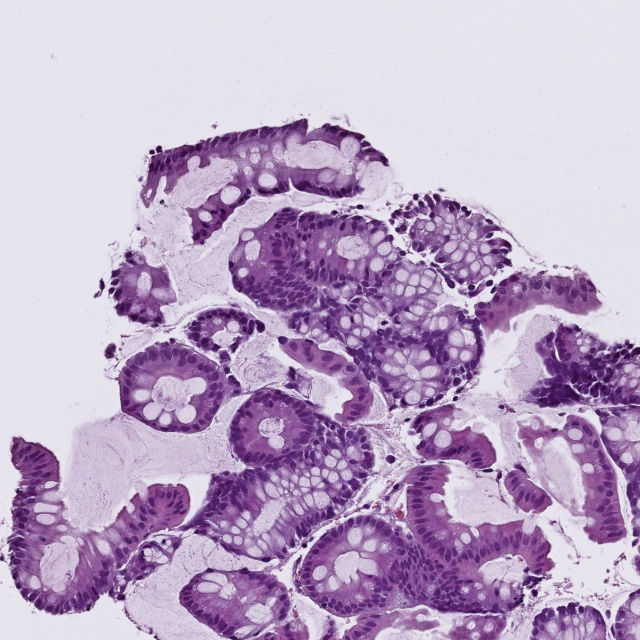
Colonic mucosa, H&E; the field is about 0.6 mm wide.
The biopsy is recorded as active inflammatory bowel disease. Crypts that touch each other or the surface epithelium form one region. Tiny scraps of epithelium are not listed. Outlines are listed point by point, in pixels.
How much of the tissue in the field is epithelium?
About 65%.
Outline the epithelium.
(387, 161) (359, 133) (330, 124) (310, 129) (307, 120) (282, 126) (231, 132) (174, 149) (158, 146) (150, 158) (140, 196) (147, 207) (160, 188) (170, 192) (192, 166) (202, 170) (214, 159) (231, 163) (232, 179) (189, 211) (192, 238) (200, 244) (253, 196) (268, 198) (298, 190) (347, 199) (363, 191) (363, 167) (385, 165); excluding (285, 155) (293, 143) (302, 148) (312, 143) (323, 143) (339, 152) (345, 148) (352, 151) (349, 171) (331, 166) (305, 168) (290, 165) (285, 160)
(13, 439) (11, 460) (21, 482) (13, 502) (11, 576) (38, 609) (76, 614) (104, 594) (124, 601) (129, 583) (153, 573) (182, 544) (171, 530) (193, 530) (231, 554) (264, 564) (286, 561) (305, 537) (352, 503) (370, 475) (374, 448) (357, 424) (374, 399) (363, 375) (373, 374) (402, 407) (428, 409) (409, 433) (418, 437) (418, 453) (432, 463) (414, 467) (404, 479) (407, 523) (419, 544) (372, 515) (325, 533) (303, 561) (304, 593) (327, 612) (358, 621) (341, 636) (331, 622) (317, 639) (376, 639) (394, 625) (423, 632) (437, 625) (419, 620) (431, 611) (453, 617) (451, 639) (499, 639) (526, 589) (553, 568) (552, 548) (539, 527) (523, 520) (472, 526) (452, 518) (444, 500) (450, 472) (441, 462) (460, 461) (488, 473) (497, 453) (485, 435) (454, 426) (461, 412) (456, 405) (432, 406) (474, 378) (486, 338) (536, 306) (583, 315) (600, 306) (599, 292) (582, 273) (516, 273) (470, 314) (442, 304) (441, 276) (423, 259) (407, 258) (383, 222) (286, 207) (240, 232) (228, 268) (235, 288) (275, 311) (293, 334) (278, 339) (282, 350) (350, 393) (334, 419) (311, 401) (314, 379) (291, 366) (282, 390) (257, 390) (230, 425) (229, 442) (250, 470) (213, 474) (204, 506) (186, 523) (191, 497) (183, 485) (158, 483) (136, 493) (108, 526) (76, 537) (77, 563) (61, 589) (44, 577) (47, 549) (74, 532) (60, 495) (61, 467) (38, 442)
(130, 250) (123, 265) (113, 273) (112, 290) (116, 309) (135, 323) (159, 324) (164, 320) (164, 309) (176, 298) (169, 275) (164, 268) (153, 266) (147, 256)
(409, 213) (414, 250) (428, 253) (457, 285) (477, 284) (511, 264) (511, 245) (495, 236) (497, 227) (479, 213) (435, 196)
(257, 321) (230, 308) (200, 314) (189, 327) (189, 337) (201, 349) (217, 353) (213, 360) (172, 342) (137, 354) (119, 377) (123, 410) (163, 433) (204, 430) (222, 407) (243, 394) (232, 373) (229, 353) (254, 334)
(562, 325) (535, 346) (547, 373) (525, 400) (543, 410) (582, 405) (598, 418) (601, 431) (580, 416) (571, 415) (562, 427) (537, 416) (534, 425) (520, 428) (519, 436) (537, 459) (553, 440) (563, 439) (585, 489) (585, 530) (602, 545) (620, 541) (627, 532) (614, 462) (627, 481) (639, 539) (639, 347) (628, 341) (610, 344) (576, 324)
(516, 463) (504, 479) (504, 485) (514, 504) (530, 514) (543, 512) (552, 503) (551, 496) (530, 479) (521, 464)
(180, 593) (196, 619) (227, 639) (310, 639) (285, 586) (263, 570) (209, 567)
(609, 631) (596, 609) (572, 602) (540, 613) (529, 639) (609, 639)
(639, 589) (632, 592) (619, 608) (614, 624) (616, 639) (639, 639)